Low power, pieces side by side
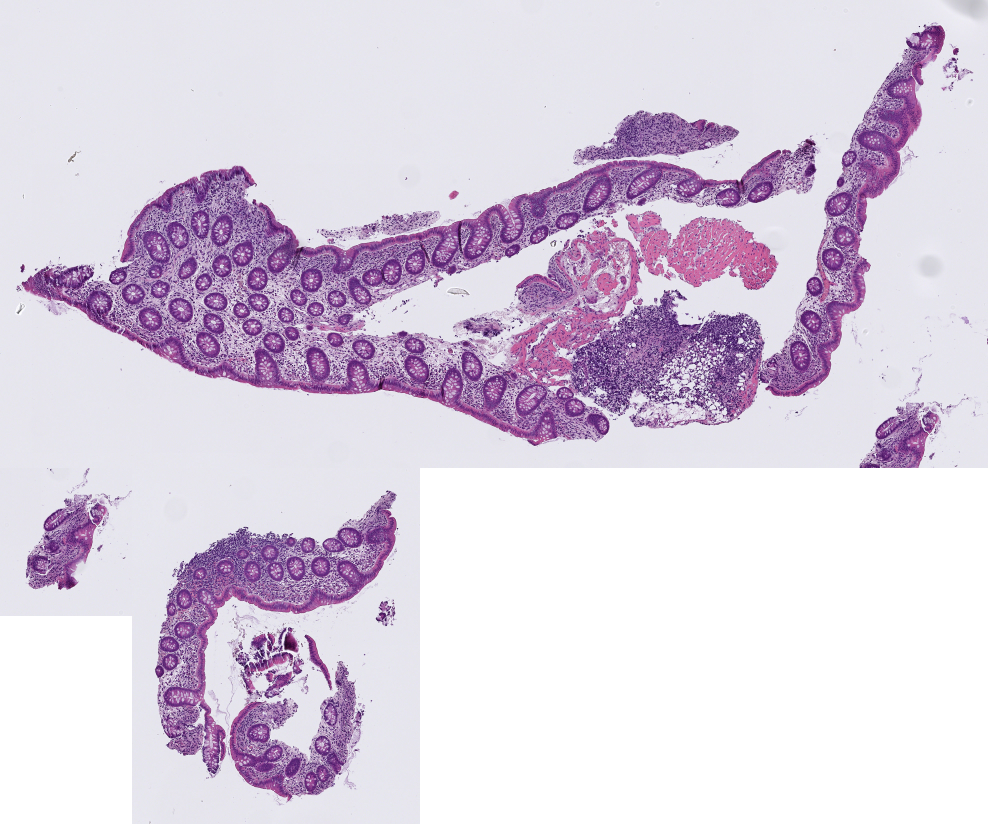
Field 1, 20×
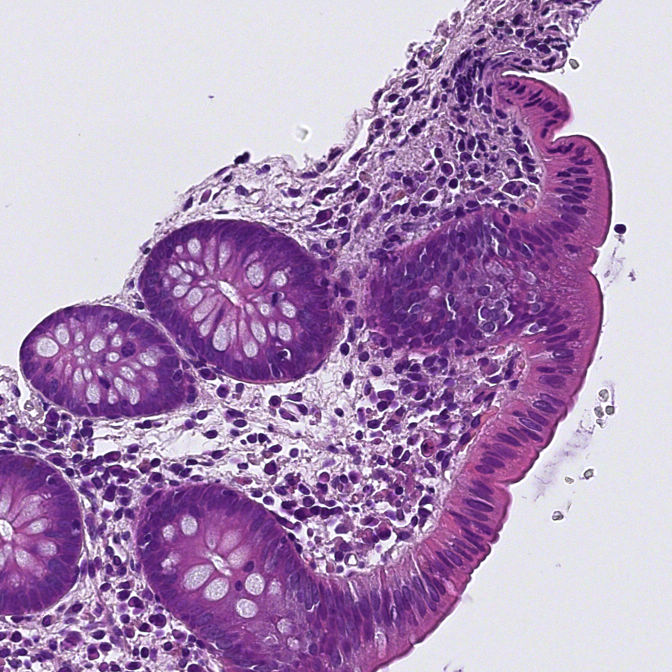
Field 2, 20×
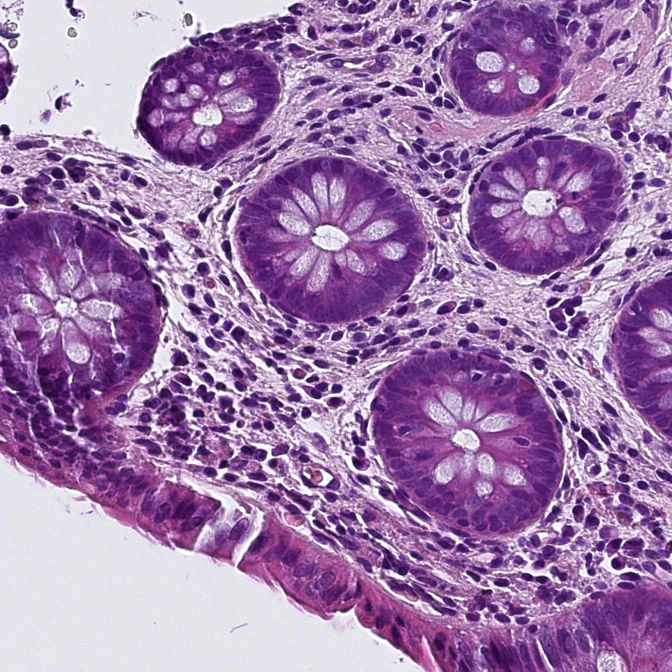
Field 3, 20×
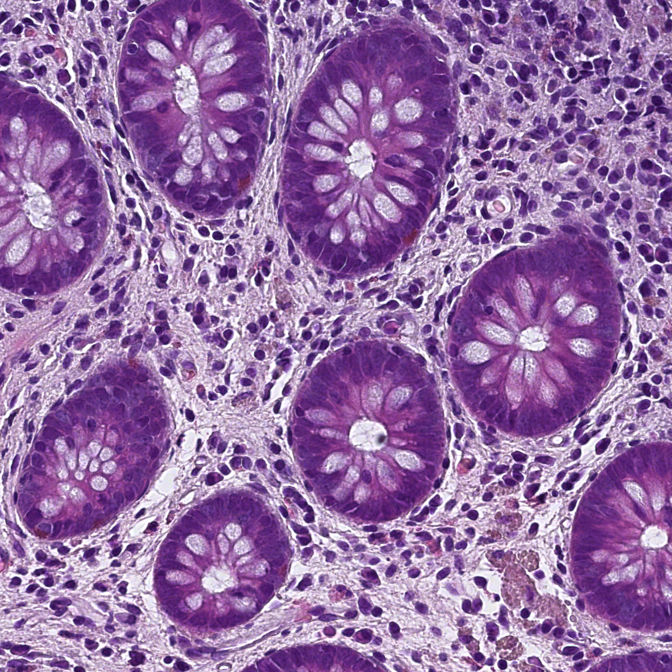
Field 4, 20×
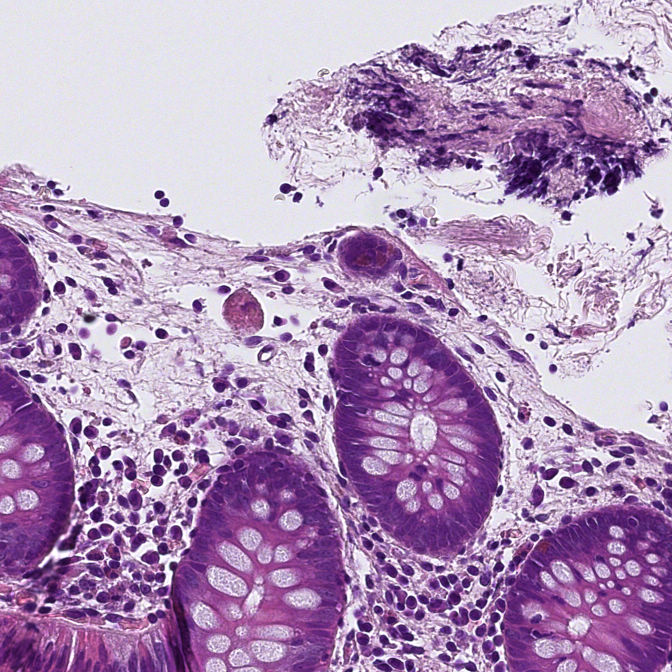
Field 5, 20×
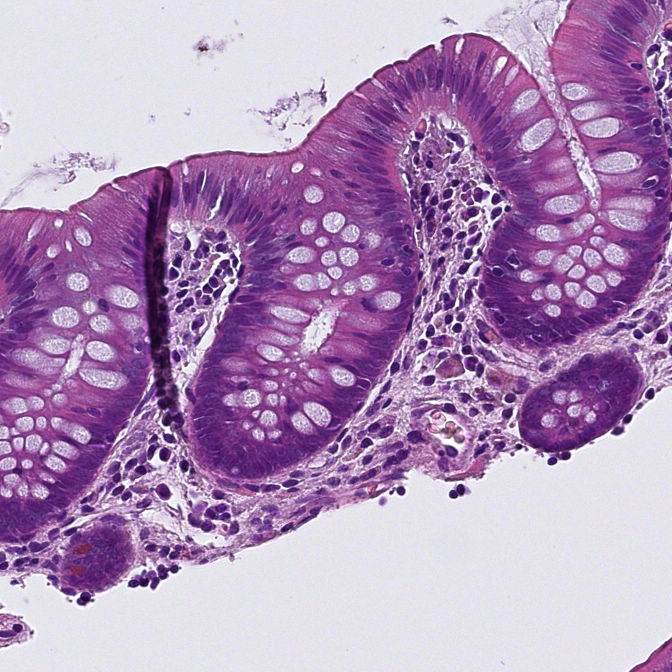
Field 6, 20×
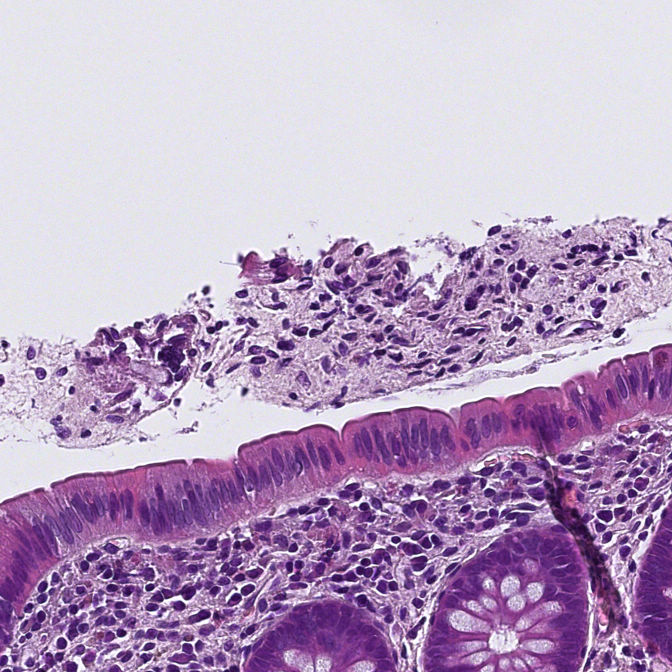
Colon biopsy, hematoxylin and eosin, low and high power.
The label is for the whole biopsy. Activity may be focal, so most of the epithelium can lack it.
Colonic mucosa without active inflammation.